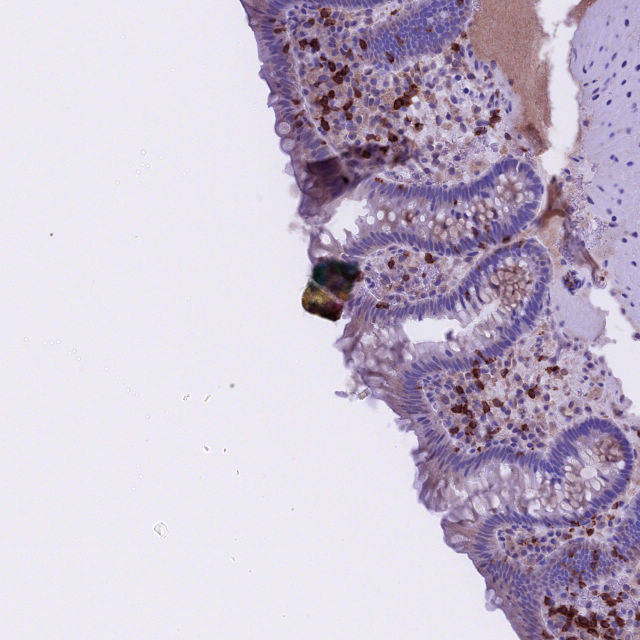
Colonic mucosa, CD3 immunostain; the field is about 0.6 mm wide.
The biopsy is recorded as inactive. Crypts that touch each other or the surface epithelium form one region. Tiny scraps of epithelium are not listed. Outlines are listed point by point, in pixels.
Epithelium:
241,0 274,131 288,157 285,167 304,197 319,206 310,218 314,309 330,321 346,321 340,338 346,356 380,391 400,431 416,437 411,455 419,499 443,515 446,543 468,557 519,639 553,639 543,613 556,596 639,563 639,494 612,537 577,541 539,567 507,557 499,530 575,526 608,510 633,482 631,443 609,419 590,417 566,429 547,451 499,445 467,454 449,439 424,390 431,375 491,363 543,325 553,281 550,257 533,243 500,247 455,288 400,304 373,298 357,273 364,257 391,245 459,256 531,233 543,201 539,169 504,158 479,179 452,186 347,172 303,108 285,13 297,4 355,11 412,0; excluding 403,326 408,321 419,322 425,318 433,320 455,319 459,322 463,331 455,335 453,330 450,329 444,334 444,341 435,342 429,340 412,343; excluding 365,200 367,214 355,220 359,232 356,235 350,231 346,232 346,238 341,243 334,237 326,224 337,213 337,209 341,206 343,201 361,202
470,0 422,2 357,37 355,50 366,63 391,69 436,55 464,31 473,13
Epithelium makes up about 45% of the tissue, in 2 regions, 2 cut by the border.